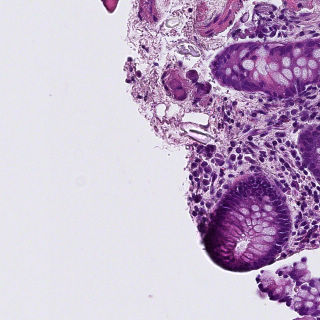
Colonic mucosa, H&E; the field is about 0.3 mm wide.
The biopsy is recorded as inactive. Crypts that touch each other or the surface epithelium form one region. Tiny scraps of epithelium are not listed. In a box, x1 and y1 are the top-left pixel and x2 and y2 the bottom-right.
Epithelium makes up about 30% of the tissue, in 4 regions, 3 cut by the border.
Epithelium:
x1=211 y1=38 x2=319 y2=101
x1=299 y1=127 x2=319 y2=184
x1=204 y1=174 x2=292 y2=273
x1=259 y1=262 x2=319 y2=319